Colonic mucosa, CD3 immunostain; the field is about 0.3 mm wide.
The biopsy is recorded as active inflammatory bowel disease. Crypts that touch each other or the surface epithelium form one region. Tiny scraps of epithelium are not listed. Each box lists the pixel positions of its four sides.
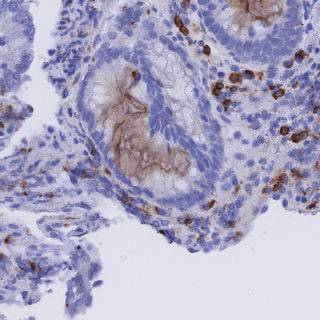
Epithelium:
left=0, top=0, right=36, bottom=96
left=75, top=3, right=225, bottom=209
left=198, top=0, right=304, bottom=65
Epithelium makes up about 35% of the tissue, in 3 regions, 2 cut by the border.